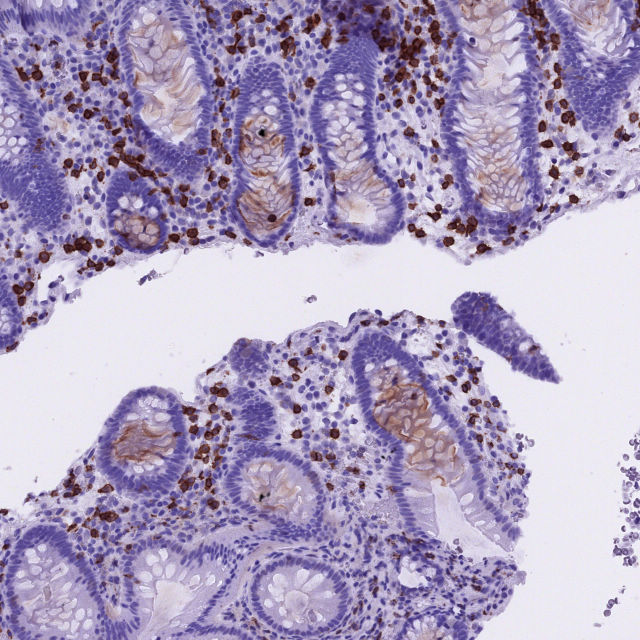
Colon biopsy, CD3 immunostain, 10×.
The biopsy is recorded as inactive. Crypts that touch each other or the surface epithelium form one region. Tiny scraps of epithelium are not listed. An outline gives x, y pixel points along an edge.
Epithelium:
0,0 0,188 29,227 52,233 63,227 71,209 68,181 49,156 37,105 2,44 23,32 79,30 95,0
127,0 117,44 133,130 154,161 180,179 198,179 208,161 214,102 191,17 181,0
251,62 237,91 229,215 248,240 270,248 297,217 301,176 283,78 270,62
357,27 337,43 309,119 329,187 328,226 355,244 382,245 400,230 406,201 377,155 373,99 378,46 369,31
435,0 454,43 440,136 461,201 485,225 515,230 544,198 527,0
543,0 559,33 558,75 584,131 605,138 615,129 621,105 639,76 639,21 632,2
120,170 106,192 107,229 127,251 151,255 165,246 166,215 153,188 136,173
0,256 0,351 5,351 16,343 26,328 26,319
258,343 242,339 228,355 239,383 227,400 240,430 223,483 230,502 254,518 256,528 248,534 229,530 195,546 159,535 129,544 121,559 123,592 117,610 66,534 50,525 34,526 17,541 4,581 8,626 16,639 138,639 153,616 159,580 189,589 191,597 150,639 254,639 232,624 214,621 252,559 271,544 318,544 337,534 319,474 294,452 266,443 280,428 277,411 244,384 259,381 268,370
372,331 352,352 355,392 365,425 388,453 387,500 404,531 392,559 402,597 424,597 445,584 434,558 444,545 436,484 451,490 465,520 504,551 514,549 522,530 489,495 483,457 418,361
456,301 453,312 457,323 515,370 539,381 559,383 559,375 540,345 493,298 469,292
165,388 144,387 129,393 107,419 98,439 100,470 116,488 133,497 172,487 188,458 183,405
254,576 249,589 253,610 266,625 286,636 308,638 331,632 343,621 351,603 351,591 342,575 318,560 288,555 267,564
393,639 467,639 468,632 462,622 425,610 406,618
Epithelium makes up about 50% of the tissue, in 14 regions, 8 cut by the border.